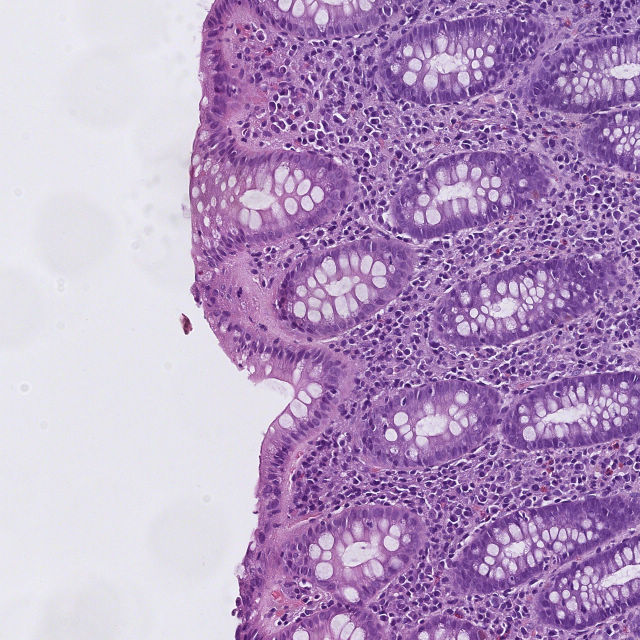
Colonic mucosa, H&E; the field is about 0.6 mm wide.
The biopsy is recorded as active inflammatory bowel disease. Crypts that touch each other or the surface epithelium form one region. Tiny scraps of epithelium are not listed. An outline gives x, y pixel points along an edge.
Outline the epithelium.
215,0 202,29 202,98 189,168 193,293 232,362 252,379 293,389 260,449 259,522 242,562 234,639 382,639 368,601 412,562 424,534 419,518 399,506 369,505 281,529 294,457 336,416 350,389 348,364 302,341 331,338 366,321 406,284 415,257 409,247 382,238 319,250 276,282 272,315 285,338 245,317 244,290 229,264 321,225 349,201 352,183 345,168 316,153 254,149 239,141 231,119 250,90 228,58 227,34 236,22 253,20 299,38 351,37 391,20 411,0; excluding 265,615 265,603 278,579 304,580 331,598 326,609 287,627 274,626; excluding 376,550 376,552 369,559 355,566 347,566 344,563 344,553 346,549 353,544 365,543 369,549; excluding 241,198 246,192 261,192 272,197 274,201 266,208 254,209 243,202
554,33 535,19 489,14 441,18 393,41 381,54 379,75 393,95 423,106 466,101 533,60
639,30 568,44 543,60 524,90 525,99 566,115 638,103 639,73 626,78 611,70 639,66
639,108 615,111 597,119 582,136 586,152 626,172 639,174
550,171 533,155 454,154 403,186 392,203 392,217 404,233 422,241 480,229 537,208 551,186
639,372 564,378 506,409 493,388 460,378 417,386 378,403 359,426 355,444 372,465 417,470 471,452 497,426 511,445 530,452 639,433; excluding 446,420 442,431 434,435 419,435 417,433 419,422 426,417 439,416; excluding 587,408 585,414 581,415 579,418 571,422 555,422 551,420 547,422 544,421 545,417 560,410 576,409 579,406 585,406
615,268 604,260 556,257 493,272 445,295 433,326 443,341 462,349 505,346 590,312 612,291
639,496 589,497 499,518 462,551 451,582 466,595 516,588 639,524
405,639 490,639 475,625 446,615 431,618
639,533 551,577 536,598 538,620 549,627 580,631 639,606 639,576 621,584 602,585 624,567 639,565
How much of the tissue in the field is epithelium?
About 55%.